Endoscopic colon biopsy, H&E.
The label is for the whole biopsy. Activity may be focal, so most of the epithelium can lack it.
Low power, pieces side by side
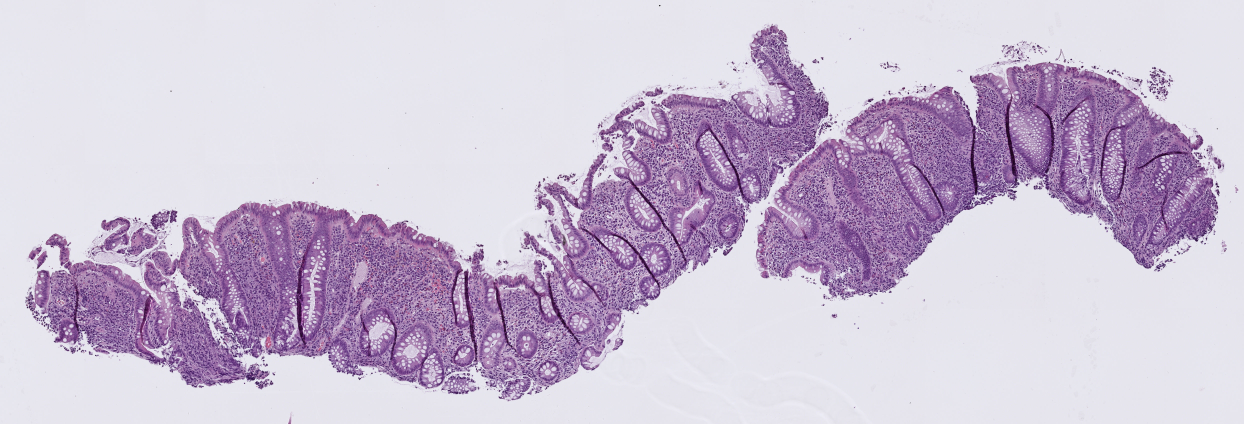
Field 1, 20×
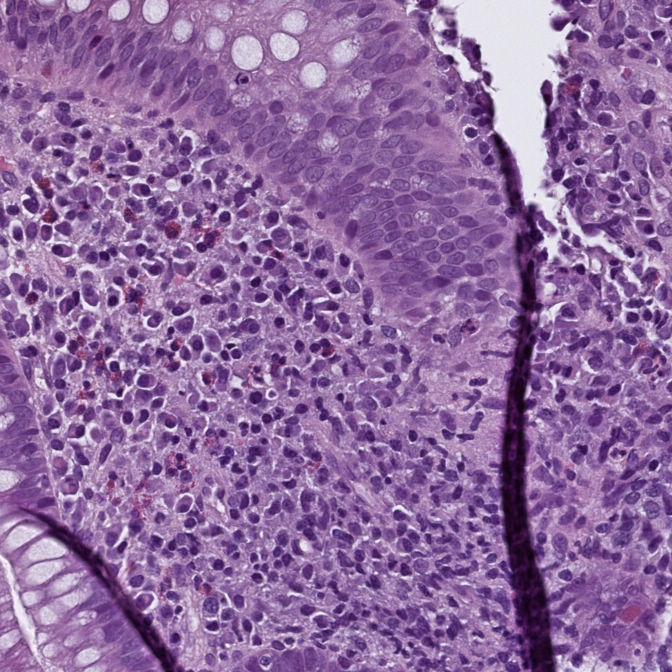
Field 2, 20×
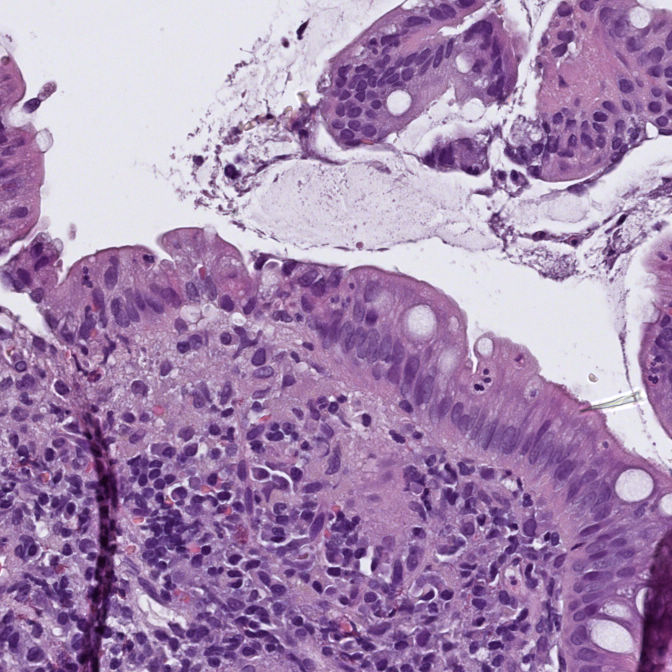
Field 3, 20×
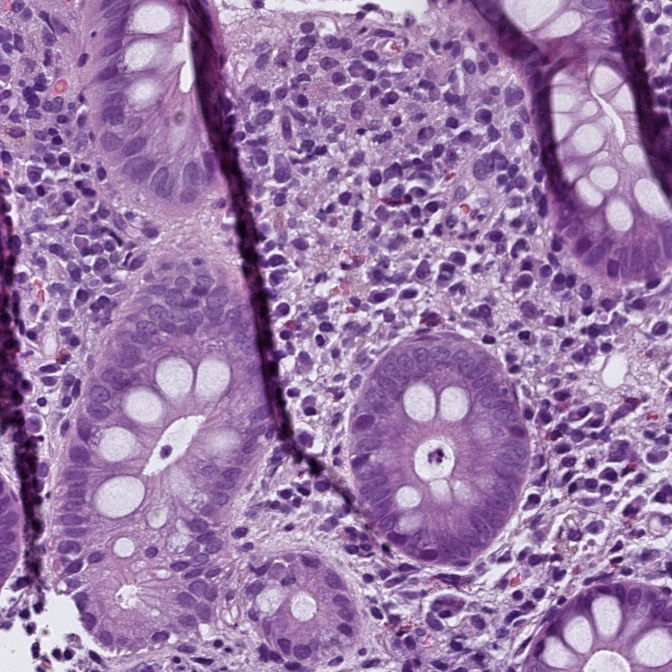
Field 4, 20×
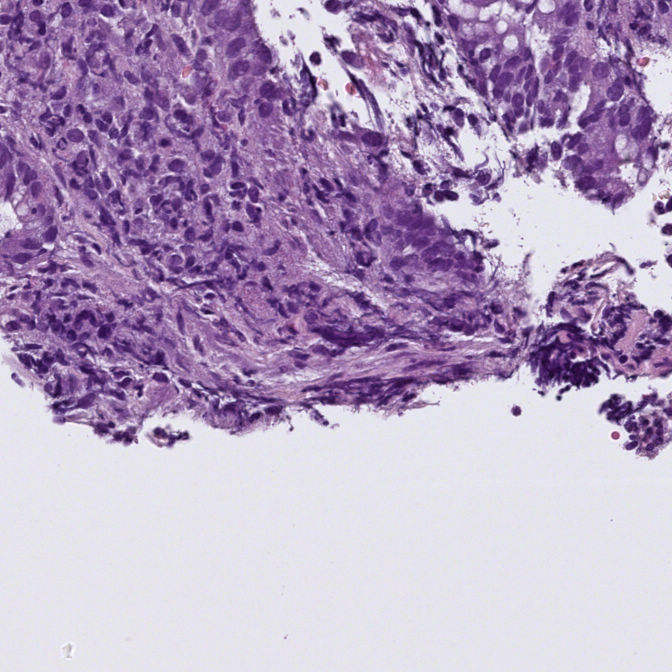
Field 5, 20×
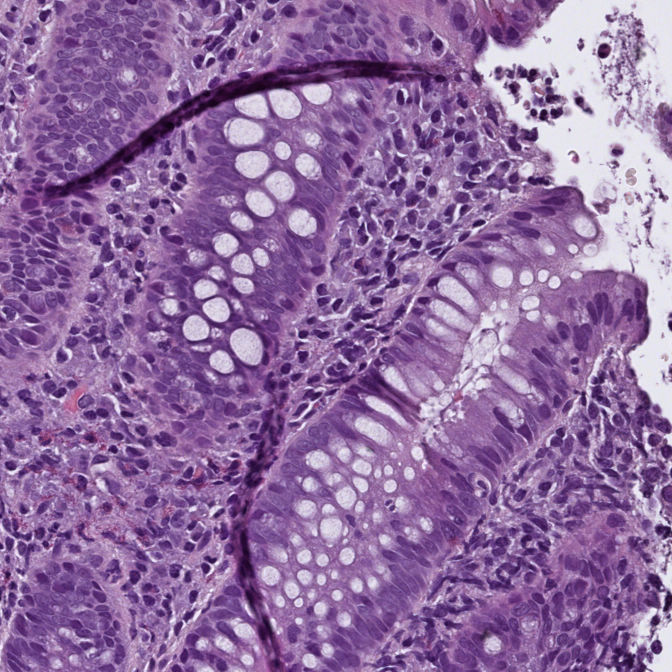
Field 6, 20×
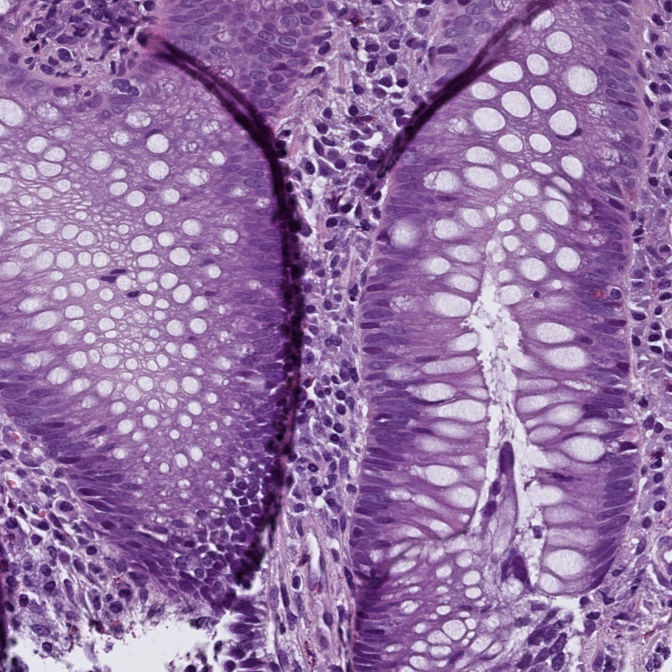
Colonic mucosa with active inflammation (intraepithelial neutrophils), in inflammatory bowel disease.